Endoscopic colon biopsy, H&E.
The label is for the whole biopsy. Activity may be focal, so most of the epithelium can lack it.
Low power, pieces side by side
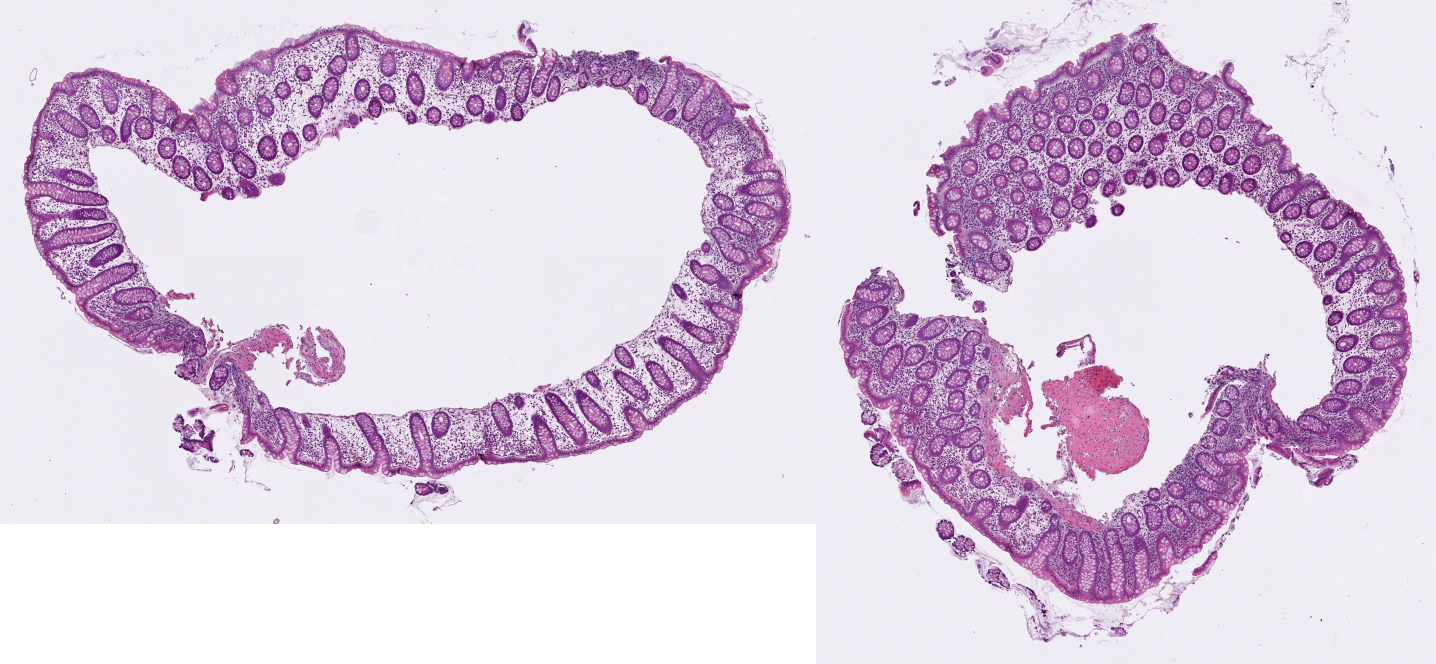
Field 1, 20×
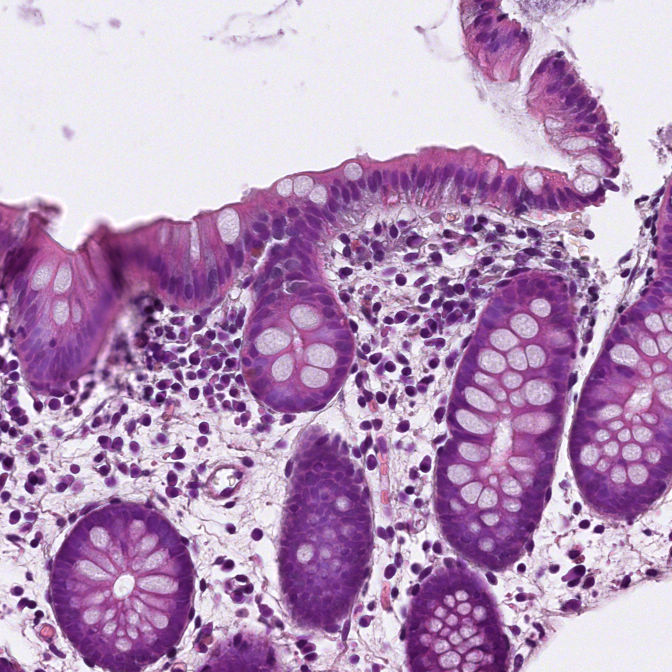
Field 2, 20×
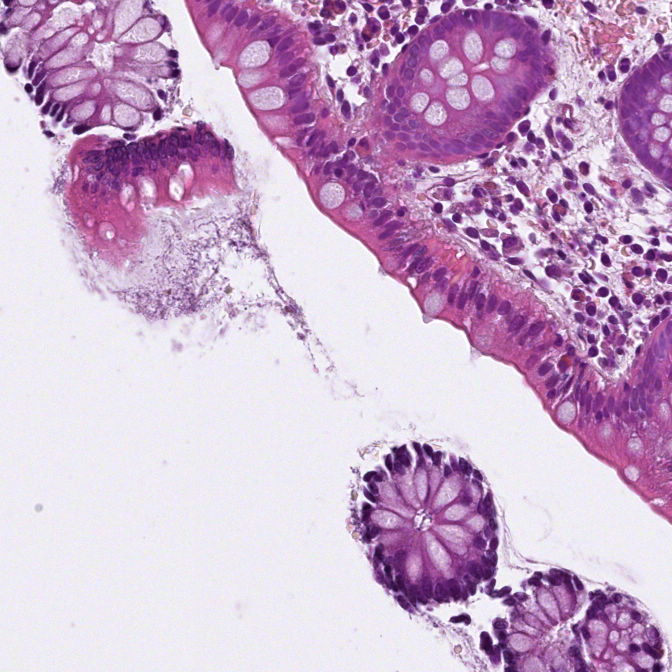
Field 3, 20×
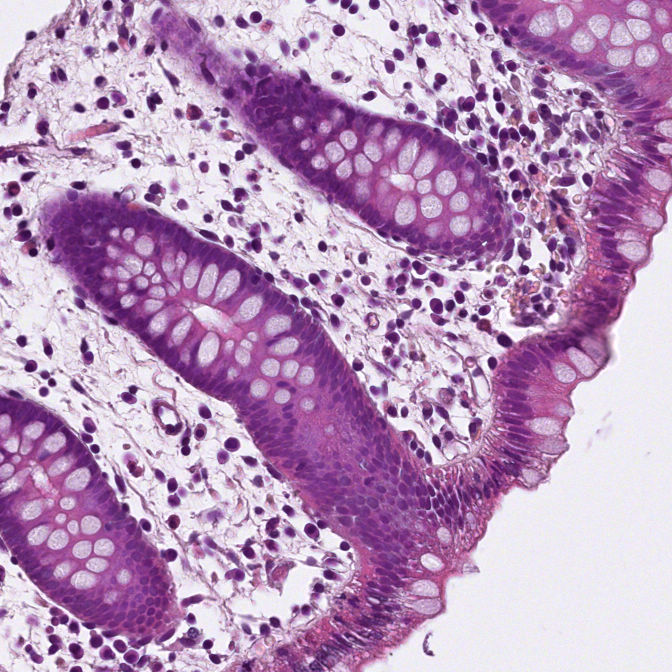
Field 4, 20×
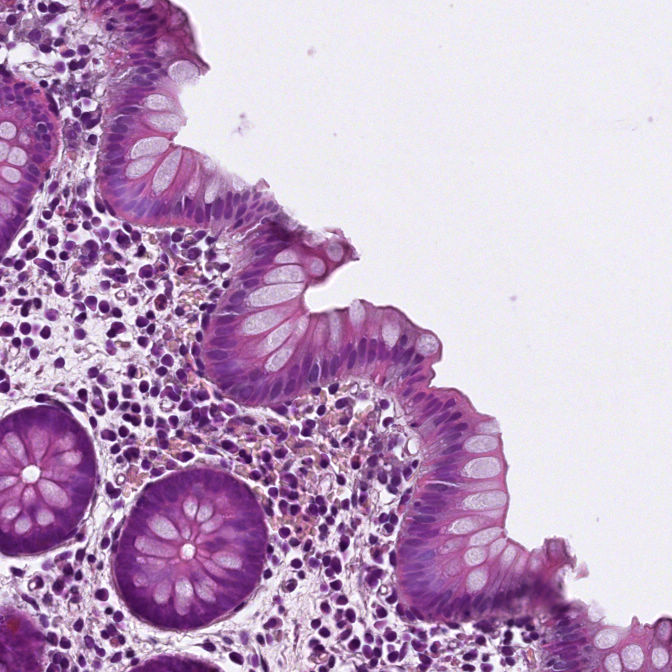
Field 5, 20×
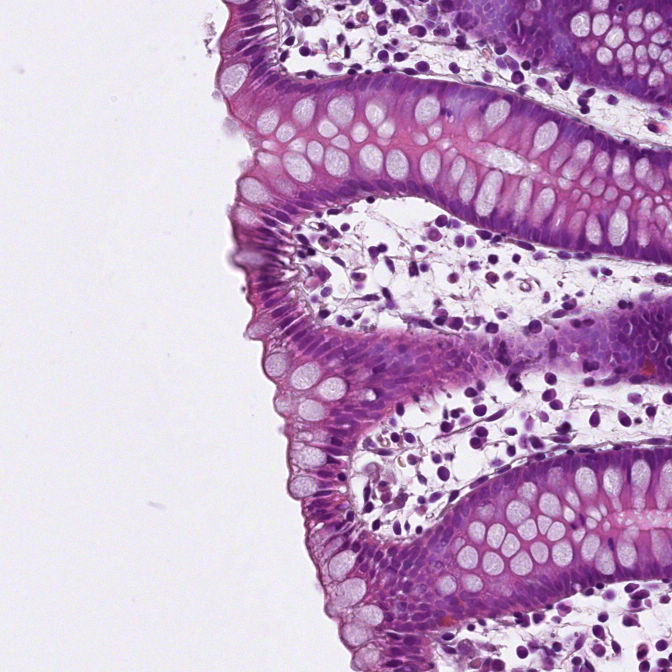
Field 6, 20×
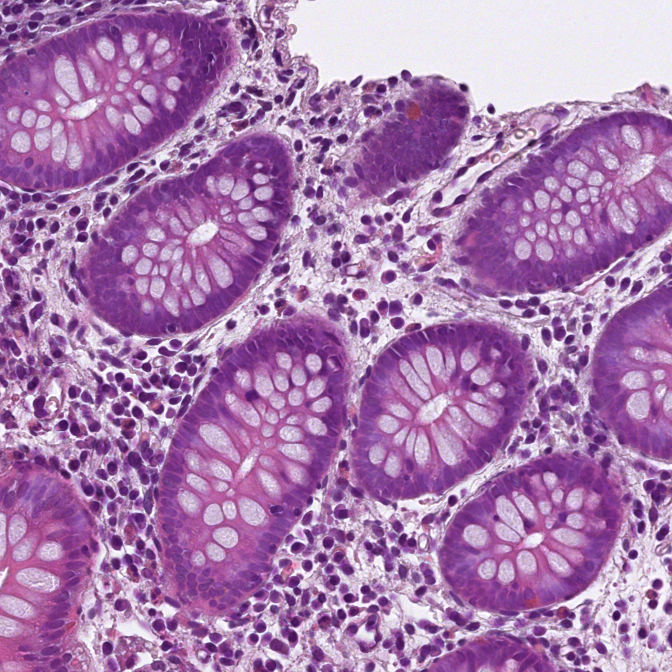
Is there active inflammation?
No active colitis: no neutrophils within the epithelium.